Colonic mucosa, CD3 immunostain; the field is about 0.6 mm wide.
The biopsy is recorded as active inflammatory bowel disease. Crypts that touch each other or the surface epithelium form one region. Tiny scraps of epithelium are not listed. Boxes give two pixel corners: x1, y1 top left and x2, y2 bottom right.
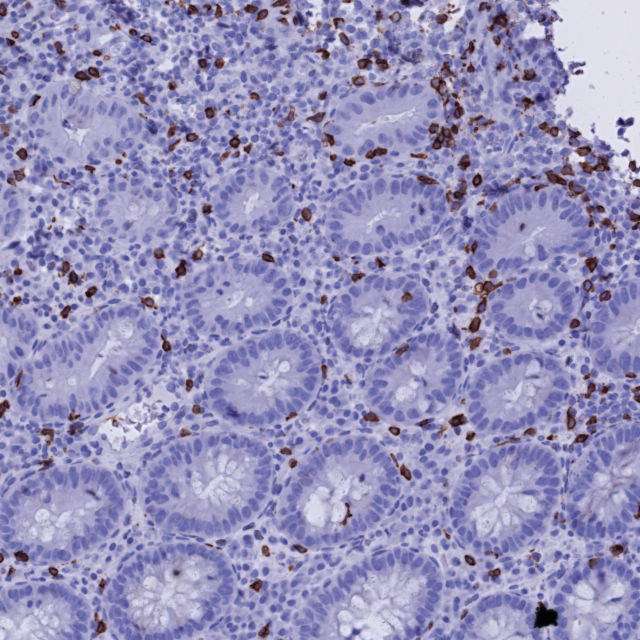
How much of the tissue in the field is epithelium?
About 45%.
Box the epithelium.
x1=28 y1=81 x2=152 y2=164
x1=322 y1=79 x2=442 y2=158
x1=0 y1=177 x2=27 y2=246
x1=94 y1=177 x2=182 y2=244
x1=213 y1=166 x2=294 y2=236
x1=326 y1=174 x2=451 y2=257
x1=468 y1=187 x2=594 y2=343
x1=0 y1=304 x2=160 y2=422
x1=182 y1=257 x2=293 y2=336
x1=206 y1=330 x2=322 y2=428
x1=328 y1=274 x2=464 y2=426
x1=464 y1=350 x2=571 y2=436
x1=587 y1=278 x2=639 y2=379
x1=0 y1=464 x2=127 y2=565
x1=139 y1=432 x2=274 y2=539
x1=277 y1=434 x2=403 y2=550
x1=447 y1=443 x2=563 y2=559
x1=565 y1=423 x2=639 y2=541
x1=0 y1=582 x2=92 y2=639
x1=106 y1=542 x2=236 y2=639
x1=294 y1=548 x2=444 y2=639
x1=452 y1=592 x2=545 y2=639
x1=552 y1=555 x2=639 y2=639